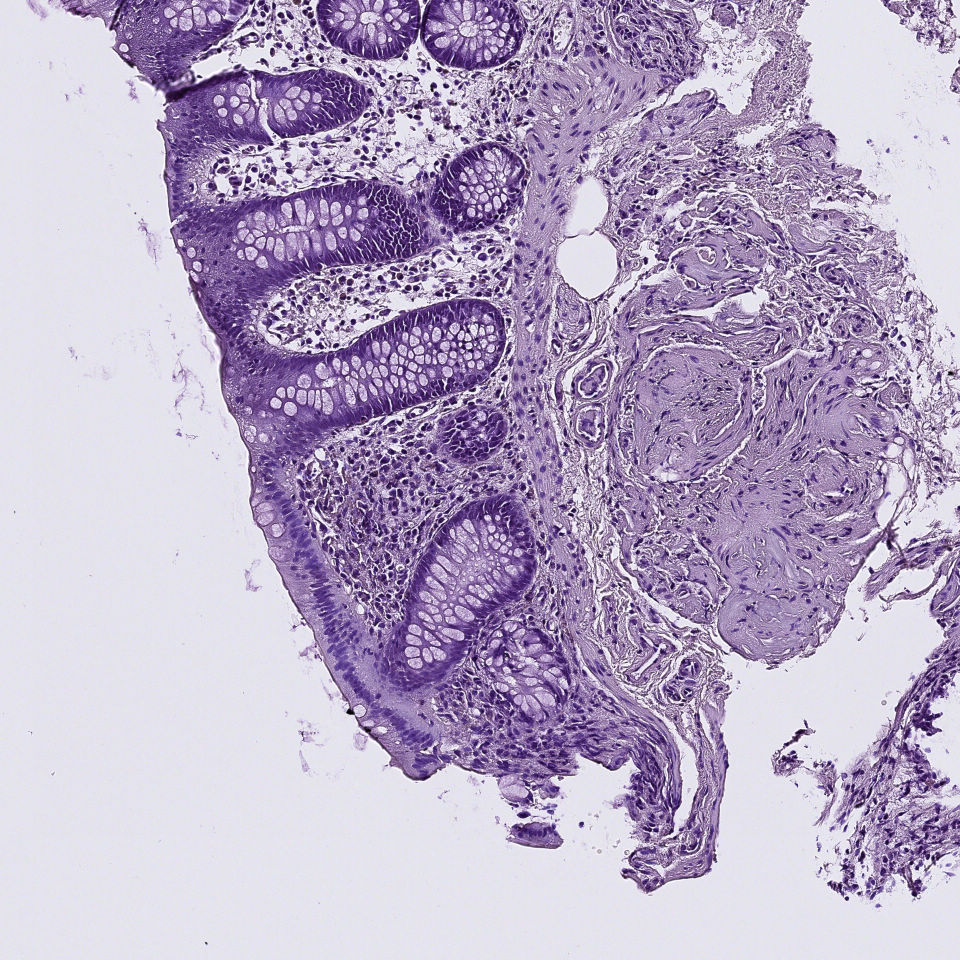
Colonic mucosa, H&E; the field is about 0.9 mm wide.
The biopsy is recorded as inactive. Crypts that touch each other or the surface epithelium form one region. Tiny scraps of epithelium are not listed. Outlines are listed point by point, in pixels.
Epithelium:
(58, 0) (75, 14) (107, 23) (121, 58) (165, 95) (163, 176) (171, 232) (220, 348) (221, 393) (248, 451) (252, 515) (352, 709) (363, 710) (360, 726) (394, 754) (407, 776) (426, 780) (451, 758) (442, 748) (442, 730) (420, 716) (417, 700) (449, 674) (487, 620) (531, 584) (537, 542) (526, 513) (513, 497) (500, 494) (467, 504) (444, 524) (414, 572) (401, 623) (375, 650) (283, 471) (329, 430) (483, 384) (505, 351) (505, 319) (488, 301) (455, 298) (404, 312) (336, 351) (288, 354) (274, 347) (257, 325) (271, 293) (326, 268) (420, 255) (433, 239) (427, 208) (398, 187) (364, 179) (215, 205) (199, 190) (197, 165) (219, 141) (267, 145) (337, 129) (362, 115) (370, 91) (352, 76) (322, 68) (290, 74) (242, 69) (198, 82) (190, 59) (227, 36) (250, 0)
(316, 9) (332, 45) (370, 61) (397, 58) (420, 37) (442, 64) (487, 70) (513, 58) (525, 34) (510, 0) (432, 0) (423, 13) (418, 0) (320, 0)
(705, 0) (709, 2) (713, 18) (717, 23) (726, 27) (730, 27) (735, 23) (735, 11) (726, 0)
(509, 148) (486, 142) (455, 158) (427, 198) (439, 221) (460, 234) (473, 233) (515, 212) (524, 197) (527, 173)
(497, 411) (485, 406) (472, 406) (449, 416) (439, 427) (437, 444) (440, 450) (464, 466) (487, 460) (499, 450) (509, 429) (504, 417)
(506, 619) (484, 645) (484, 671) (520, 722) (530, 727) (550, 723) (573, 686) (569, 661) (538, 627)
(510, 830) (509, 841) (525, 847) (553, 850) (559, 848) (564, 841) (554, 824) (517, 823)
Epithelium makes up about 25% of the tissue, in 7 regions, 3 cut by the border.